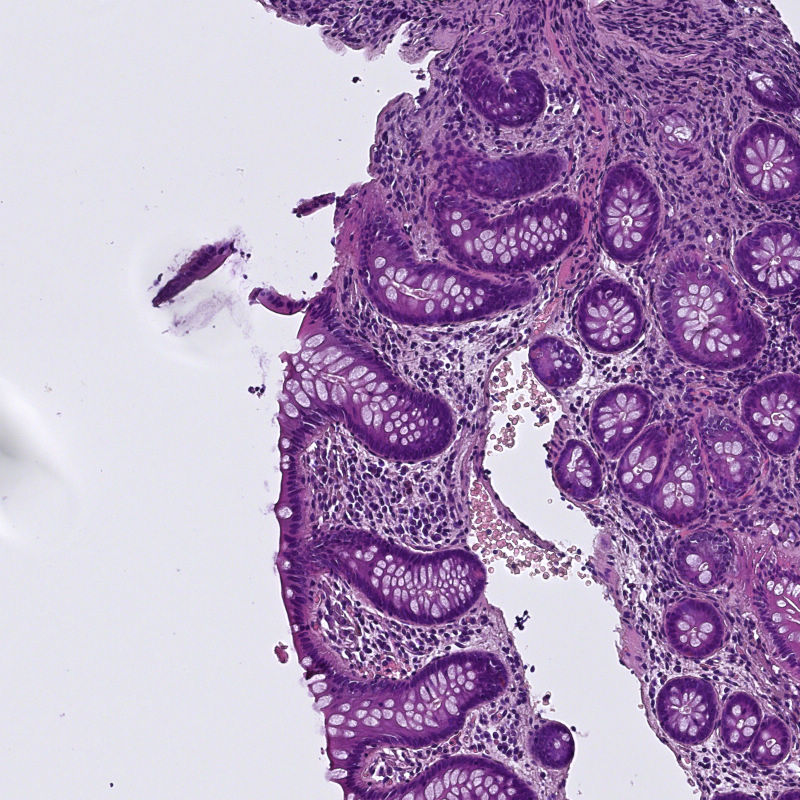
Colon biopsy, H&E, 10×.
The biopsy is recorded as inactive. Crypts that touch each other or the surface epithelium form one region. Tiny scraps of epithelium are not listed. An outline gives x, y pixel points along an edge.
Epithelium makes up about 45% of the tissue, in 20 regions, 6 cut by the border.
Epithelium:
(462, 69) (462, 92) (473, 108) (494, 126) (517, 129) (533, 123) (545, 109) (545, 88) (530, 69) (514, 72) (508, 81) (475, 59)
(653, 110) (648, 117) (650, 131) (670, 160) (688, 166) (696, 158) (700, 147) (700, 127) (694, 116) (678, 106)
(759, 122) (735, 145) (734, 169) (741, 186) (764, 202) (789, 199) (799, 193) (799, 143) (781, 126)
(743, 64) (745, 89) (756, 103) (786, 114) (799, 107) (799, 93) (770, 61) (755, 56)
(234, 245) (231, 242) (218, 241) (204, 246) (166, 284) (155, 300) (160, 304) (171, 301) (195, 282) (212, 274) (231, 255)
(294, 211) (301, 217) (333, 204) (341, 243) (369, 300) (388, 318) (418, 328) (478, 321) (525, 305) (538, 291) (527, 274) (559, 258) (585, 226) (582, 208) (568, 197) (544, 199) (498, 218) (457, 196) (435, 197) (429, 213) (443, 248) (470, 268) (511, 278) (494, 281) (421, 260) (373, 184) (352, 186) (342, 196) (319, 195)
(565, 164) (559, 155) (550, 151) (500, 159) (474, 154) (461, 162) (459, 175) (477, 195) (505, 201) (536, 193) (555, 183)
(622, 162) (609, 171) (600, 193) (598, 237) (613, 259) (627, 264) (649, 248) (663, 207) (655, 185) (643, 170)
(679, 252) (664, 268) (657, 288) (666, 341) (679, 357) (699, 367) (728, 371) (748, 363) (765, 341) (762, 322) (742, 305) (719, 268) (696, 253)
(768, 223) (739, 244) (735, 264) (754, 288) (777, 297) (799, 288) (799, 231) (788, 224)
(255, 290) (252, 297) (269, 310) (303, 314) (300, 348) (287, 357) (278, 400) (276, 565) (292, 644) (324, 717) (332, 781) (343, 799) (538, 799) (507, 766) (476, 755) (448, 756) (394, 786) (365, 777) (381, 749) (419, 749) (448, 739) (472, 711) (503, 694) (510, 676) (498, 656) (471, 650) (435, 659) (403, 679) (364, 678) (326, 645) (313, 621) (322, 575) (341, 576) (390, 616) (433, 627) (456, 620) (481, 599) (487, 572) (462, 549) (423, 554) (362, 529) (310, 530) (303, 454) (328, 429) (343, 426) (387, 459) (429, 459) (450, 444) (454, 416) (442, 398) (406, 383) (349, 332) (331, 287) (300, 299)
(538, 338) (528, 352) (528, 363) (536, 378) (553, 389) (574, 385) (583, 372) (580, 355) (559, 337)
(604, 278) (584, 293) (577, 307) (577, 323) (582, 337) (591, 348) (603, 354) (616, 355) (638, 342) (646, 322) (638, 298) (629, 286)
(799, 378) (779, 375) (759, 384) (744, 398) (742, 419) (754, 440) (736, 419) (723, 414) (704, 415) (698, 419) (696, 431) (683, 429) (672, 434) (666, 424) (648, 421) (652, 409) (648, 394) (629, 384) (613, 387) (597, 399) (591, 411) (591, 431) (601, 448) (617, 461) (616, 476) (626, 496) (671, 525) (683, 527) (696, 521) (706, 507) (705, 468) (717, 486) (732, 495) (745, 491) (761, 466) (758, 445) (776, 455) (796, 449)
(571, 440) (560, 451) (553, 474) (565, 493) (585, 502) (593, 499) (601, 489) (603, 474) (591, 449) (579, 440)
(687, 599) (666, 616) (667, 637) (681, 655) (702, 659) (712, 655) (721, 647) (726, 629) (712, 604) (699, 599)
(689, 534) (676, 550) (680, 577) (706, 591) (736, 573) (774, 657) (799, 683) (799, 556) (720, 530)
(550, 721) (531, 735) (528, 747) (532, 756) (543, 766) (559, 770) (567, 767) (573, 760) (575, 741) (566, 725)
(684, 676) (671, 680) (659, 693) (657, 715) (670, 737) (692, 746) (709, 738) (715, 726) (718, 703) (709, 683)
(734, 694) (722, 711) (720, 737) (728, 748) (742, 753) (762, 767) (780, 763) (792, 745) (790, 731) (747, 693)